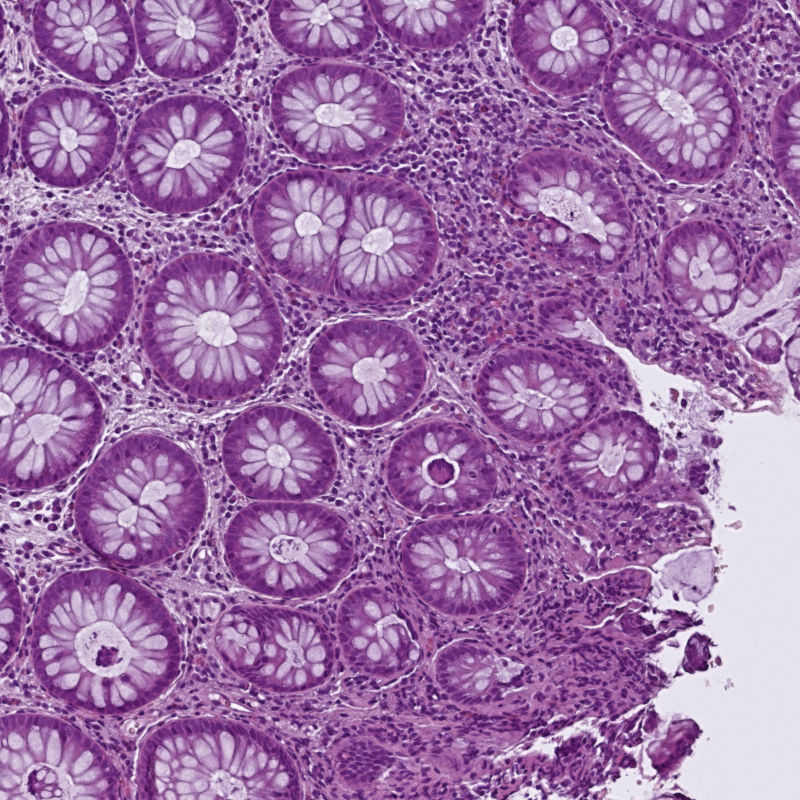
Colonic mucosa, H&E; the field is about 0.7 mm wide.
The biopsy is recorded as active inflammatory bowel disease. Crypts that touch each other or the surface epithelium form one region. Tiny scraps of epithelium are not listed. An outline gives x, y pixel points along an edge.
Epithelium makes up about 50% of the tissue, in 34 regions, 12 cut by the border.
Epithelium:
(0, 89) (0, 167) (7, 155) (10, 139) (10, 115)
(61, 87) (29, 106) (19, 136) (22, 155) (35, 176) (53, 187) (73, 189) (90, 185) (115, 153) (119, 127) (100, 97)
(33, 17) (41, 52) (100, 87) (124, 80) (139, 54) (165, 78) (211, 73) (231, 57) (239, 31) (227, 0) (137, 0) (133, 18) (121, 0) (41, 0)
(217, 100) (172, 97) (138, 119) (123, 159) (143, 203) (168, 214) (193, 212) (233, 184) (248, 142) (237, 116); excluding (199, 146) (199, 154) (184, 166) (172, 167) (167, 164) (169, 154) (179, 142) (194, 142)
(269, 26) (283, 48) (308, 58) (358, 54) (376, 23) (400, 43) (439, 51) (475, 28) (486, 0) (273, 0)
(272, 93) (271, 115) (279, 135) (296, 154) (315, 163) (345, 165) (371, 158) (396, 141) (405, 120) (405, 103) (396, 86) (365, 67) (306, 66) (285, 75); excluding (316, 110) (322, 105) (337, 105) (343, 110) (350, 112) (354, 118) (349, 123) (331, 125) (319, 122) (316, 117)
(514, 13) (510, 42) (527, 73) (564, 95) (583, 92) (603, 78) (610, 123) (653, 169) (698, 184) (730, 166) (740, 143) (742, 112) (730, 82) (710, 60) (659, 36) (638, 37) (616, 51) (614, 32) (592, 0) (528, 0); excluding (562, 27) (568, 27) (574, 30) (577, 36) (577, 43) (567, 50) (559, 49) (552, 43) (553, 33)
(618, 0) (654, 27) (701, 44) (736, 32) (749, 8) (749, 0)
(799, 83) (780, 99) (770, 132) (777, 175) (799, 208)
(47, 224) (29, 235) (7, 264) (3, 297) (17, 325) (65, 352) (100, 349) (123, 328) (133, 308) (130, 261) (112, 236) (92, 225); excluding (84, 272) (88, 282) (87, 292) (82, 304) (73, 312) (62, 314) (59, 311) (59, 307) (65, 297) (65, 290) (70, 279) (78, 271)
(190, 253) (167, 266) (147, 292) (141, 347) (158, 375) (179, 391) (206, 400) (239, 397) (264, 383) (283, 349) (282, 318) (250, 271) (215, 253); excluding (195, 320) (208, 312) (225, 314) (229, 318) (229, 325) (236, 339) (230, 344) (216, 346) (199, 334)
(254, 205) (256, 245) (279, 274) (356, 304) (411, 295) (430, 276) (439, 254) (432, 210) (419, 194) (391, 180) (293, 170) (272, 181); excluding (376, 229) (386, 229) (391, 233) (390, 239) (392, 244) (381, 254) (370, 252) (364, 249) (364, 242) (369, 234); excluding (296, 220) (302, 214) (310, 213) (320, 221) (321, 226) (314, 234) (301, 235) (297, 230)
(527, 155) (510, 173) (499, 201) (519, 218) (532, 247) (569, 270) (614, 270) (634, 236) (618, 187) (581, 154) (545, 150); excluding (543, 193) (562, 191) (577, 196) (599, 221) (599, 234) (577, 231) (548, 215) (542, 209)
(659, 255) (661, 283) (677, 312) (695, 329) (705, 330) (738, 306) (757, 307) (785, 272) (799, 265) (799, 244) (778, 240) (745, 268) (726, 231) (689, 221) (668, 237)
(0, 349) (0, 481) (38, 490) (88, 459) (103, 433) (104, 410) (91, 383) (31, 346)
(354, 318) (336, 324) (310, 351) (309, 376) (331, 413) (371, 427) (399, 418) (416, 402) (427, 366) (418, 342) (406, 330) (386, 321)
(484, 366) (476, 384) (483, 414) (496, 428) (531, 446) (565, 439) (558, 466) (567, 484) (583, 498) (613, 502) (642, 490) (653, 479) (662, 450) (657, 430) (628, 410) (613, 410) (596, 419) (604, 394) (583, 366) (525, 348) (495, 356)
(538, 308) (539, 332) (560, 348) (589, 360) (607, 356) (610, 353) (608, 347) (596, 344) (592, 336) (582, 330) (581, 326) (592, 323) (621, 348) (629, 351) (633, 348) (632, 341) (611, 319) (603, 295) (595, 288) (588, 287) (547, 300)
(755, 330) (745, 339) (744, 347) (753, 358) (773, 366) (782, 363) (799, 401) (799, 354) (793, 352) (799, 344) (799, 326) (786, 339) (769, 327)
(158, 433) (113, 446) (76, 495) (81, 538) (104, 563) (133, 569) (164, 560) (190, 542) (204, 518) (208, 495) (193, 458)
(259, 406) (237, 418) (222, 443) (229, 477) (259, 500) (231, 522) (226, 560) (241, 584) (256, 592) (312, 598) (343, 578) (354, 554) (344, 518) (307, 502) (328, 489) (336, 452) (324, 430) (301, 411)
(393, 446) (387, 481) (395, 497) (419, 515) (474, 510) (496, 490) (498, 474) (485, 445) (459, 424) (426, 422)
(1, 567) (0, 672) (11, 659) (19, 644) (25, 620) (24, 604) (17, 585) (11, 575)
(67, 573) (47, 590) (33, 623) (31, 659) (43, 687) (100, 716) (156, 700) (179, 674) (183, 654) (166, 607) (119, 573); excluding (85, 628) (94, 624) (109, 623) (121, 632) (135, 652) (123, 672) (118, 675) (102, 676) (83, 663) (83, 658) (77, 649) (78, 635)
(214, 622) (212, 643) (222, 663) (262, 690) (301, 693) (323, 684) (333, 672) (335, 646) (325, 626) (310, 614) (238, 605)
(355, 591) (341, 605) (338, 615) (339, 642) (348, 664) (381, 679) (412, 670) (425, 654) (407, 612) (380, 587)
(503, 519) (436, 519) (413, 528) (400, 555) (413, 590) (454, 617) (492, 613) (511, 603) (524, 584) (527, 558) (517, 532)
(435, 660) (435, 676) (442, 689) (467, 708) (487, 707) (525, 692) (541, 677) (524, 654) (478, 639) (461, 640)
(657, 629) (667, 635) (673, 630) (684, 630) (702, 621) (695, 621) (685, 612) (667, 609) (662, 612) (666, 617) (658, 623)
(704, 634) (693, 634) (686, 644) (682, 666) (690, 674) (704, 672) (709, 668) (709, 661) (712, 656) (710, 649) (714, 644)
(0, 716) (0, 799) (119, 798) (118, 769) (82, 731) (37, 713)
(141, 746) (135, 799) (302, 799) (289, 754) (251, 726) (186, 717)
(351, 736) (336, 748) (334, 768) (345, 786) (366, 790) (379, 782) (393, 765) (391, 754) (371, 738)
(695, 723) (673, 724) (661, 738) (650, 745) (648, 755) (657, 773) (663, 776) (671, 773) (687, 756) (700, 732)